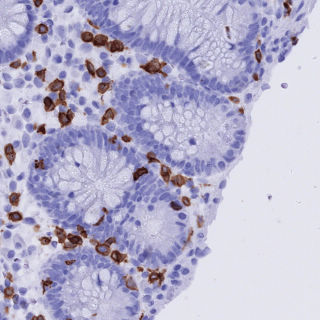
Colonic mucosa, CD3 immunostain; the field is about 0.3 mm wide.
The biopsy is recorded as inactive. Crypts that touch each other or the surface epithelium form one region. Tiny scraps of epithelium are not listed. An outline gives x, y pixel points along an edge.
Epithelium makes up about 60% of the tissue, in 4 regions, 3 cut by the border.
Epithelium:
(33, 0) (0, 0) (0, 68) (21, 58) (32, 43) (37, 26)
(39, 145) (26, 190) (50, 219) (148, 269) (168, 268) (194, 237) (187, 204) (129, 144) (97, 124) (77, 124)
(73, 0) (93, 28) (185, 78) (148, 72) (116, 83) (110, 102) (135, 143) (187, 177) (211, 178) (233, 168) (250, 130) (245, 109) (233, 97) (258, 78) (264, 24) (258, 2)
(41, 267) (41, 303) (51, 319) (140, 318) (139, 285) (108, 254) (86, 245) (69, 246)